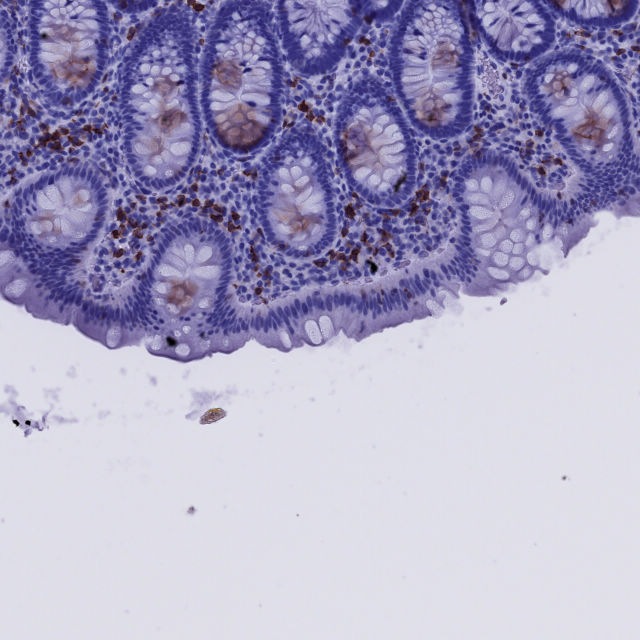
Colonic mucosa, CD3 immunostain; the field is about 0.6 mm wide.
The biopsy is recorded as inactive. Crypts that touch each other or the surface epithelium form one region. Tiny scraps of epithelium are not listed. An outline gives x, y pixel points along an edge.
Epithelium:
(639, 141) (611, 73) (576, 51) (552, 54) (525, 74) (524, 91) (575, 167) (566, 191) (536, 188) (510, 156) (477, 150) (453, 175) (459, 227) (443, 254) (373, 285) (317, 290) (260, 308) (236, 298) (228, 236) (194, 217) (162, 230) (148, 265) (128, 286) (92, 295) (87, 259) (108, 220) (111, 193) (98, 168) (79, 162) (0, 200) (0, 295) (104, 347) (142, 344) (182, 363) (231, 354) (250, 342) (288, 352) (363, 341) (434, 318) (461, 296) (491, 296) (532, 279) (543, 268) (542, 247) (567, 256) (600, 213) (638, 217)
(3, 11) (0, 11) (0, 86) (11, 73) (18, 52) (16, 29)
(29, 0) (30, 70) (53, 105) (79, 103) (94, 92) (108, 66) (108, 9) (103, 0)
(109, 0) (125, 13) (143, 13) (157, 0)
(177, 7) (161, 11) (141, 30) (120, 81) (122, 149) (135, 177) (155, 190) (182, 180) (201, 147) (196, 30) (189, 14)
(263, 0) (225, 3) (209, 30) (202, 61) (204, 124) (222, 147) (236, 154) (262, 147) (282, 121) (283, 67) (270, 30) (271, 12)
(291, 64) (303, 75) (331, 70) (360, 26) (386, 21) (402, 0) (278, 0) (281, 36)
(365, 78) (349, 88) (334, 122) (337, 156) (357, 193) (376, 205) (395, 205) (412, 193) (416, 145) (391, 96) (379, 81)
(396, 94) (418, 130) (455, 137) (471, 124) (475, 99) (468, 26) (496, 58) (528, 62) (555, 39) (553, 18) (539, 0) (407, 0) (389, 47)
(545, 0) (560, 16) (585, 27) (626, 23) (638, 9) (638, 0)
(306, 129) (283, 138) (264, 162) (257, 184) (256, 209) (267, 240) (292, 259) (319, 255) (338, 234) (325, 145)
Epithelium makes up about 65% of the tissue, in 11 regions, 8 cut by the border.